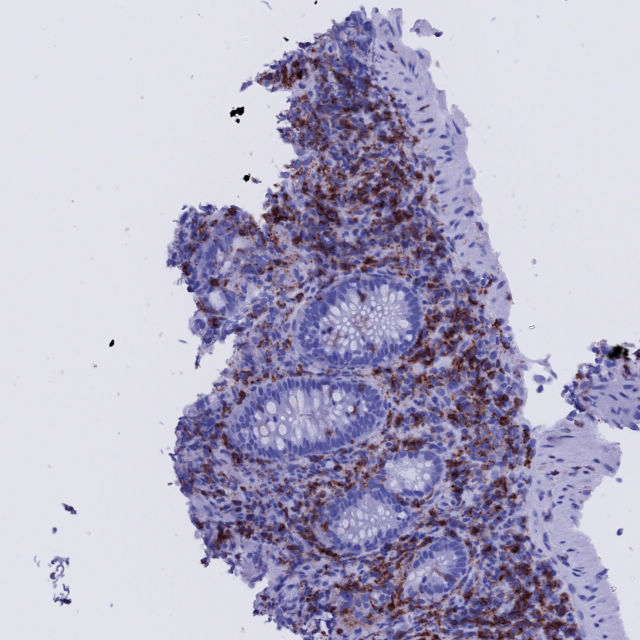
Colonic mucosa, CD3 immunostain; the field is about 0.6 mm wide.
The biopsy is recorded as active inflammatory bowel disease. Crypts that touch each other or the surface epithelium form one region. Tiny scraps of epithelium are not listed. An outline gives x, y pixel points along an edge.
Epithelium:
247,217 228,215 222,219 202,253 195,305 208,318 233,315 245,302 246,279 257,249 256,234
225,436 231,450 270,461 322,456 373,434 386,400 363,380 288,377 254,392
418,297 383,274 345,279 299,312 293,336 303,355 316,364 362,369 408,357 421,340
440,456 422,448 383,454 362,484 336,494 326,503 320,523 326,540 341,551 357,554 398,538 410,525 414,505 431,495 443,479
459,537 439,536 415,553 401,575 410,596 438,598 456,589 470,563 468,550
Epithelium makes up about 20% of the tissue, in 5 regions.